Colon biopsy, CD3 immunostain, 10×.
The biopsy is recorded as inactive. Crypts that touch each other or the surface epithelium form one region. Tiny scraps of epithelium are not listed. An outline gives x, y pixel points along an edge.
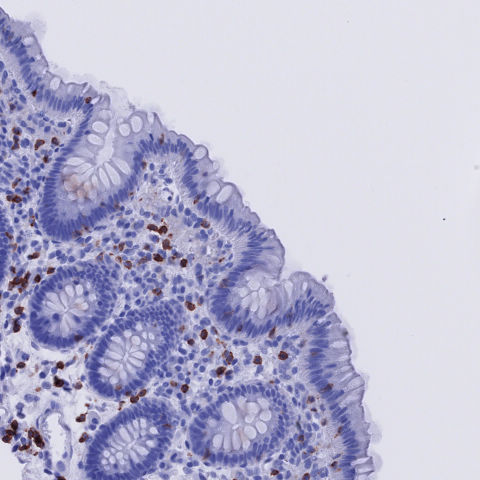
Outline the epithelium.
0,7 0,53 30,101 78,121 40,194 45,233 71,241 95,230 130,200 148,168 170,167 183,197 231,240 231,270 210,304 216,321 249,339 298,333 305,348 300,366 326,410 330,479 377,479 383,463 371,449 367,383 352,362 350,335 326,286 304,271 286,273 278,235 223,177 208,148 173,131 156,113 131,107 123,115 106,93 53,72 38,34
0,204 0,289 7,276 12,247 12,228 9,217
115,267 95,259 64,267 47,279 28,306 33,338 52,350 64,350 92,335 113,309 119,290
181,306 164,302 136,309 111,326 88,360 92,389 106,399 135,397 186,329 187,316
287,396 275,383 263,381 229,387 193,421 193,451 225,467 253,464 274,454 295,420
171,408 160,400 146,400 104,425 82,459 85,479 141,479 152,473 174,435
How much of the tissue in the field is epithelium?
About 55%.